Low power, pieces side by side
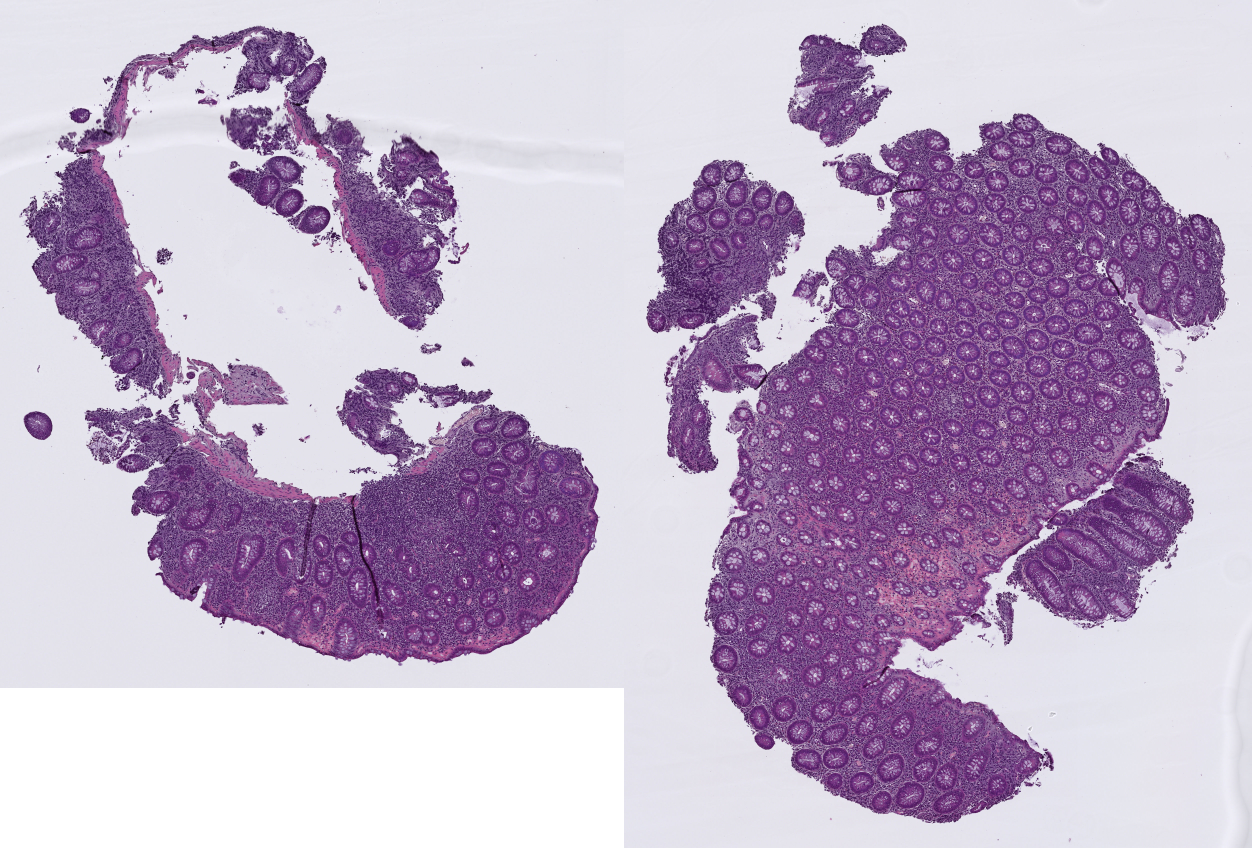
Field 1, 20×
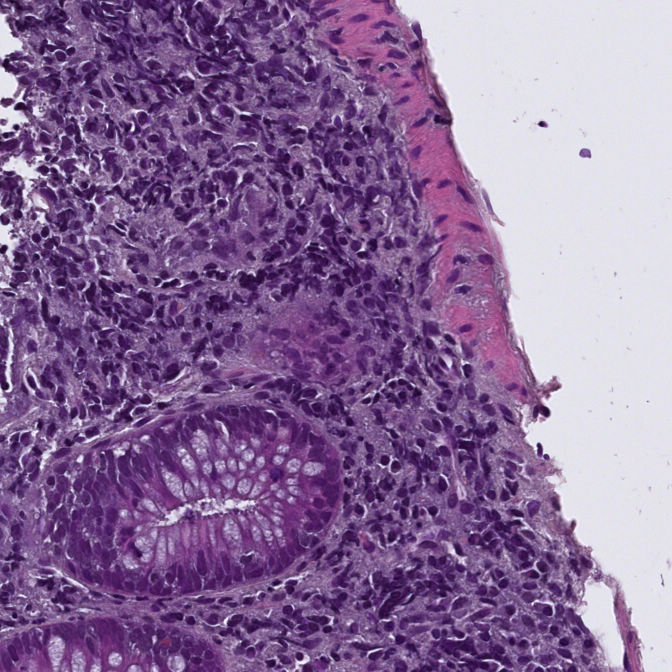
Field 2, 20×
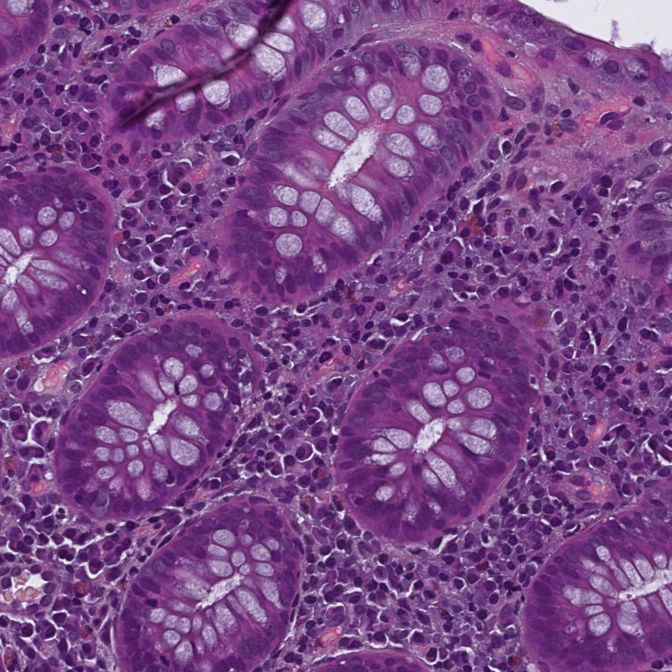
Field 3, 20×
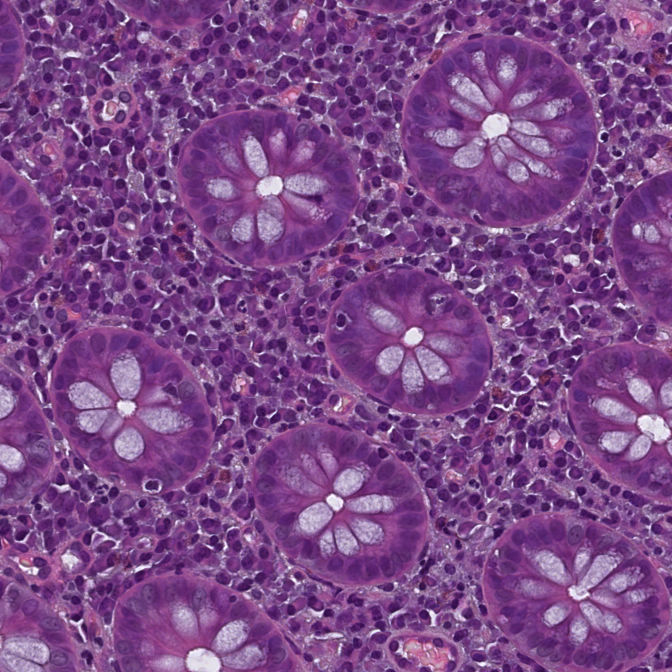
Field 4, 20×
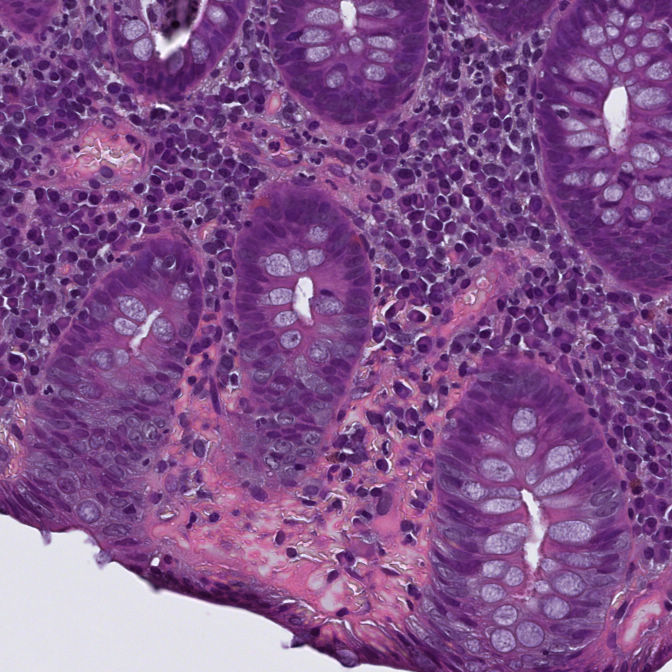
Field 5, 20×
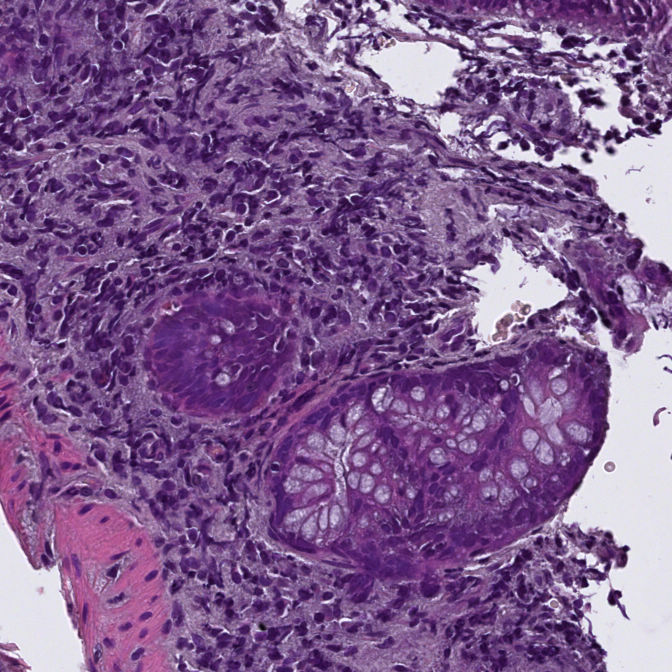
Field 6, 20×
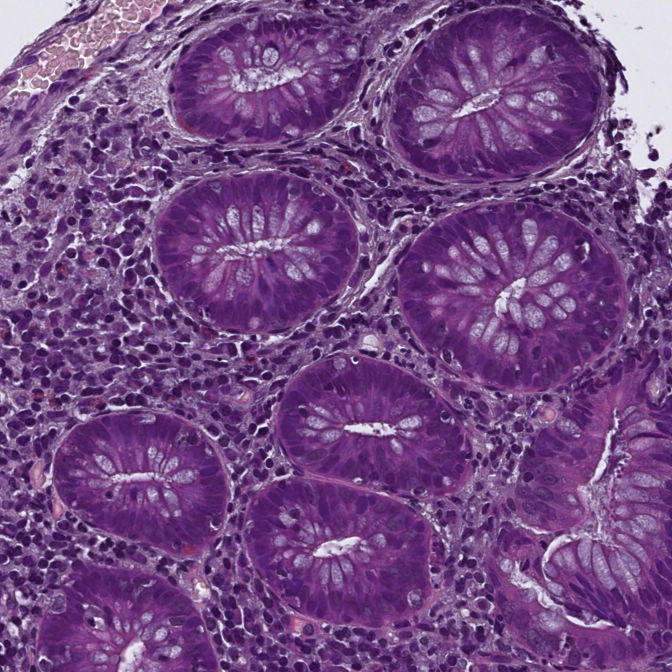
Colon biopsy, hematoxylin and eosin, low and high power.
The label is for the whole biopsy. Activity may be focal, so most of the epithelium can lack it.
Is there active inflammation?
Inflammatory bowel disease, active.